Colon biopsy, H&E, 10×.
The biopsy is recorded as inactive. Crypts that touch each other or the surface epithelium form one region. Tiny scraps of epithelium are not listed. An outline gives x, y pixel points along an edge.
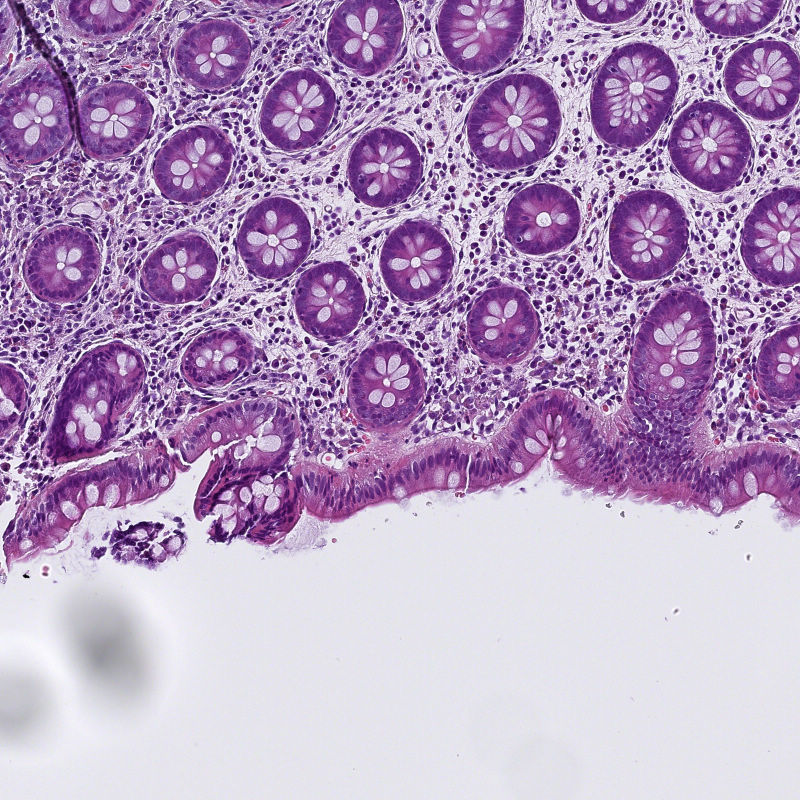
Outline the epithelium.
0,85 0,156 11,163 42,162 71,133 96,158 127,155 144,140 154,114 147,97 130,84 102,86 75,111 73,88 50,64 39,64 16,84
3,0 0,0 0,60 7,51 10,39 10,19
67,15 83,37 107,39 129,32 160,0 66,0
211,126 181,132 161,150 153,172 156,184 168,197 192,203 212,195 225,182 234,151 227,138
210,20 195,26 178,42 175,63 180,75 192,84 219,89 244,73 252,49 238,26
311,70 287,73 262,105 261,129 281,150 293,152 313,146 329,127 336,96 328,82
347,0 333,15 327,43 350,68 363,75 374,74 386,68 399,50 404,30 401,8 395,0
446,0 437,34 454,67 483,73 515,50 525,24 524,0
537,76 516,74 502,78 475,100 468,114 470,147 493,168 506,171 532,164 546,156 558,138 562,125 558,99 551,86
575,0 578,8 585,16 602,24 614,24 629,19 637,14 648,1
643,42 627,44 609,56 590,98 591,122 599,137 626,149 643,145 656,134 673,108 680,83 672,60 660,48
696,102 673,126 668,143 670,157 688,181 710,192 723,192 737,182 753,146 741,119 714,101
693,8 703,26 735,38 763,29 775,19 784,0 693,0
777,40 747,45 732,56 724,71 731,100 748,115 767,122 788,115 799,99 798,55
70,226 50,230 38,237 26,256 25,279 41,298 57,302 73,300 98,275 101,258 89,235
196,235 169,238 145,263 143,285 154,299 169,305 190,302 210,287 218,259 212,247
282,197 263,200 252,208 237,236 245,264 265,279 290,275 305,260 312,242 306,215 297,204
391,128 369,132 349,155 351,188 362,201 379,208 405,200 423,173 423,161 414,143
424,220 408,221 396,229 380,257 384,281 406,302 438,294 452,276 456,261 445,236
562,187 533,185 514,197 508,206 504,231 518,250 541,256 559,251 577,236 580,209
661,191 626,195 612,214 610,253 625,274 640,281 670,271 688,245 686,214 674,198
799,187 778,189 762,198 744,223 744,262 756,278 776,287 799,283
0,363 0,436 23,416 27,398 24,384 18,373 10,366
799,453 758,442 710,449 704,405 715,328 705,301 675,290 641,326 625,403 609,419 555,390 533,398 487,444 442,437 399,459 337,470 317,462 288,464 299,429 284,406 235,401 147,450 129,450 65,477 9,522 2,549 8,565 34,558 64,540 90,509 123,508 165,493 206,451 213,459 196,493 196,517 214,517 210,525 220,542 266,546 285,537 303,514 340,522 425,492 484,491 524,479 546,459 571,484 616,498 681,503 717,517 765,494 799,520
134,348 121,342 99,346 71,370 47,436 53,459 89,458 112,443 121,416 141,390 146,374
237,329 213,330 197,338 182,360 185,375 200,387 219,387 236,378 253,356 252,344
338,262 310,269 297,284 296,313 305,330 324,340 351,332 365,308 363,287 350,268
391,341 369,347 354,366 349,381 356,417 366,428 380,434 395,433 411,422 420,409 425,387 421,366 411,351
502,285 487,290 467,320 468,336 481,356 496,363 515,364 533,348 538,319 524,293
799,324 775,334 762,347 758,359 761,388 769,398 784,403 799,400
140,522 132,526 127,533 127,546 142,558 150,560 154,556 152,543 156,538 158,526 150,522
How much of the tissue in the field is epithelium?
About 45%.